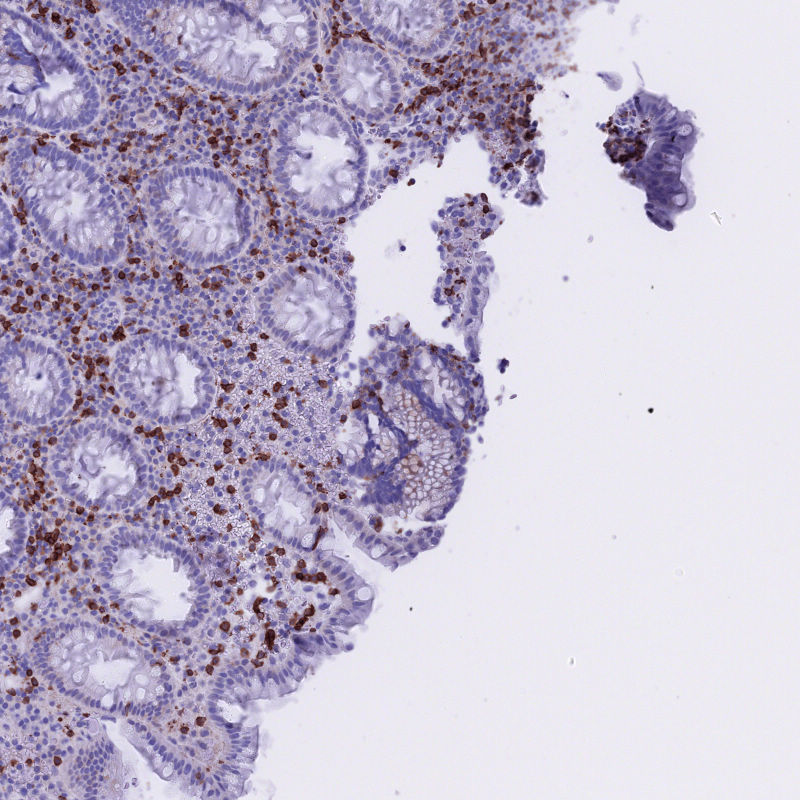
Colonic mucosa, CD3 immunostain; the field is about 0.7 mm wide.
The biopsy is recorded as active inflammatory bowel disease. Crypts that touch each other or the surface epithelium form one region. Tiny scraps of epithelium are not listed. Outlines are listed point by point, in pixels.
Epithelium makes up about 45% of the tissue, in 18 regions, 8 cut by the border.
Epithelium:
(0, 5) (0, 117) (45, 130) (88, 125) (100, 107) (88, 70) (47, 28)
(93, 0) (158, 60) (231, 93) (279, 87) (319, 46) (306, 0); excluding (245, 45) (256, 40) (268, 42) (277, 50) (277, 54) (273, 58) (274, 66) (264, 66) (262, 64) (262, 54) (260, 52) (248, 51)
(312, 102) (289, 109) (278, 121) (272, 174) (290, 203) (328, 221) (358, 207) (366, 191) (368, 154) (334, 107); excluding (343, 137) (343, 145) (350, 149) (350, 155) (345, 162) (341, 165) (335, 165) (322, 174) (320, 177) (321, 180) (316, 188) (313, 185) (307, 185) (302, 191) (295, 188) (293, 185) (293, 177) (302, 177) (305, 181) (309, 182) (313, 178) (313, 167) (315, 163) (313, 148) (311, 146) (304, 146) (298, 142) (298, 138) (301, 134) (305, 133) (316, 137) (324, 136) (333, 140) (339, 140)
(346, 39) (325, 62) (329, 88) (343, 108) (370, 122) (384, 120) (395, 113) (402, 98) (397, 69) (372, 45)
(346, 0) (368, 30) (406, 55) (433, 56) (457, 25) (453, 0)
(639, 90) (623, 108) (651, 130) (653, 145) (646, 160) (635, 167) (633, 179) (646, 193) (647, 216) (669, 230) (673, 227) (670, 217) (685, 211) (690, 204) (690, 190) (684, 176) (697, 142) (697, 129) (690, 116) (669, 100)
(0, 193) (0, 261) (10, 258) (18, 240) (11, 208)
(14, 148) (7, 156) (12, 193) (44, 237) (82, 265) (114, 266) (126, 247) (128, 230) (106, 179) (87, 161) (54, 145) (27, 143)
(160, 172) (147, 183) (144, 199) (151, 227) (170, 252) (190, 266) (206, 267) (238, 255) (251, 237) (253, 222) (234, 181) (222, 171) (199, 166)
(17, 337) (0, 347) (0, 398) (14, 418) (41, 425) (62, 415) (70, 404) (72, 374) (59, 352) (40, 341)
(446, 350) (422, 339) (404, 346) (395, 367) (356, 396) (350, 437) (340, 442) (333, 433) (328, 439) (337, 466) (372, 481) (368, 498) (377, 511) (391, 518) (413, 512) (423, 527) (377, 533) (359, 514) (318, 498) (294, 462) (271, 453) (254, 458) (239, 474) (241, 496) (257, 524) (305, 555) (335, 588) (339, 603) (321, 629) (293, 642) (281, 664) (260, 666) (232, 656) (215, 673) (206, 712) (221, 737) (216, 762) (195, 762) (157, 731) (176, 700) (174, 677) (158, 655) (112, 628) (76, 618) (37, 631) (30, 655) (40, 677) (72, 704) (120, 719) (123, 734) (148, 768) (186, 796) (247, 795) (261, 747) (258, 701) (298, 691) (325, 659) (352, 647) (351, 629) (373, 609) (374, 589) (330, 544) (341, 533) (369, 559) (395, 571) (435, 549) (445, 535) (439, 522) (465, 482) (470, 454) (465, 432) (474, 411) (471, 381); excluding (90, 672) (90, 667) (97, 664) (100, 660) (105, 664) (117, 660) (123, 660) (133, 664) (132, 667) (120, 675) (119, 682) (114, 681) (107, 686) (102, 684)
(117, 350) (114, 373) (129, 405) (144, 418) (177, 427) (208, 412) (216, 380) (198, 349) (145, 332); excluding (181, 355) (185, 355) (187, 358) (187, 362) (193, 367) (200, 370) (200, 373) (194, 378) (194, 393) (197, 402) (192, 407) (189, 406) (189, 403) (186, 400) (180, 387) (179, 378) (181, 375) (179, 357)
(290, 266) (257, 296) (258, 319) (286, 350) (327, 361) (352, 339) (354, 298) (326, 268) (312, 263)
(489, 257) (477, 266) (471, 278) (463, 317) (463, 346) (466, 355) (474, 362) (481, 361) (482, 340) (479, 334) (484, 325) (484, 309) (491, 296) (490, 280) (495, 274) (495, 267)
(0, 488) (0, 517) (7, 509) (10, 509) (13, 515) (8, 528) (8, 536) (4, 538) (9, 549) (0, 554) (0, 583) (3, 584) (11, 579) (11, 570) (20, 559) (27, 537) (26, 515) (17, 500)
(73, 425) (51, 457) (50, 469) (62, 492) (94, 511) (116, 512) (134, 505) (148, 479) (134, 441) (105, 421); excluding (101, 462) (105, 458) (118, 457) (127, 467) (132, 467) (135, 474) (133, 476) (128, 474) (124, 477) (116, 474) (106, 474) (104, 472) (106, 467) (102, 465)
(111, 535) (100, 549) (97, 576) (119, 614) (163, 639) (197, 628) (209, 611) (213, 588) (200, 558) (151, 531); excluding (133, 560) (145, 561) (150, 555) (158, 559) (172, 560) (173, 570) (181, 572) (189, 581) (187, 591) (181, 594) (190, 605) (182, 619) (156, 618) (154, 608) (142, 604) (144, 599) (151, 596) (151, 592) (147, 589) (129, 590) (136, 580) (130, 567)
(101, 728) (82, 742) (63, 764) (66, 783) (75, 799) (128, 799) (132, 767)